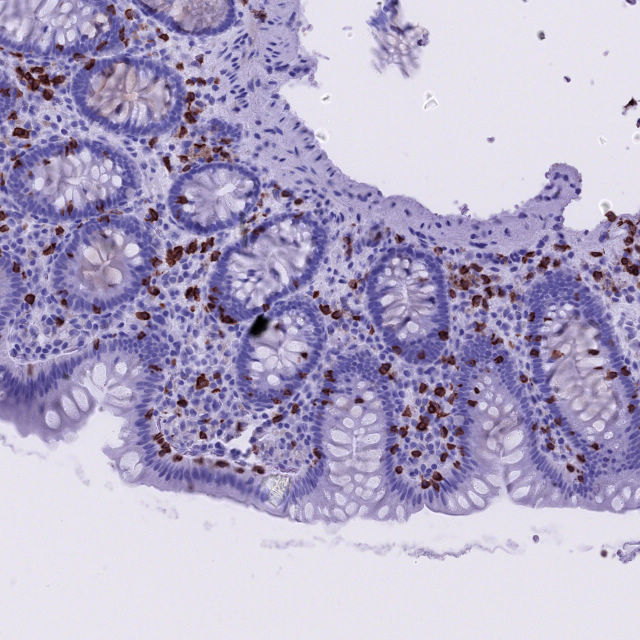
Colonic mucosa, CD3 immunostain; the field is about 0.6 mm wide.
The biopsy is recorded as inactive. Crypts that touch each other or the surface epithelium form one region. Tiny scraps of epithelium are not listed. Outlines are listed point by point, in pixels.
Epithelium:
0,71 0,122 12,114 20,97 20,92 19,89 11,81 9,77
0,0 0,45 14,52 83,58 116,51 126,39 122,19 107,0
73,78 71,94 80,113 115,135 160,137 180,124 187,109 184,79 156,61 128,56 93,61
134,0 147,15 189,37 219,35 236,20 234,0
391,0 370,21 378,44 375,56 382,65 395,65 403,69 407,65 418,63 414,47 415,39 409,26 403,20 404,15 400,2
0,253 0,419 46,443 86,425 101,404 123,421 121,443 105,453 131,486 230,500 303,524 402,522 424,508 469,516 504,490 530,508 639,510 639,389 610,312 570,269 528,291 527,347 538,389 571,444 572,466 543,451 516,361 501,338 480,333 465,339 453,378 458,458 416,483 404,473 388,373 368,350 343,356 325,375 309,416 313,461 300,475 190,462 168,451 155,424 167,355 157,336 106,337 37,365 10,359 8,332 26,288 21,270
139,167 113,146 89,139 63,140 38,147 17,161 8,187 16,203 29,213 54,221 76,221 130,199 140,184
157,235 143,222 119,215 77,232 52,270 59,302 76,313 101,313 131,302 157,267
253,172 229,161 192,167 173,183 168,195 171,214 198,235 232,229 259,205 261,182
328,230 303,212 264,221 218,260 208,283 211,310 224,321 244,321 306,286 328,255
390,248 366,278 367,308 397,355 410,364 430,364 440,356 450,331 446,275 427,251 405,245
309,301 295,300 258,318 242,339 235,370 245,400 261,407 282,403 302,386 321,359 325,325
Epithelium makes up about 50% of the tissue, in 12 regions, 5 cut by the border.